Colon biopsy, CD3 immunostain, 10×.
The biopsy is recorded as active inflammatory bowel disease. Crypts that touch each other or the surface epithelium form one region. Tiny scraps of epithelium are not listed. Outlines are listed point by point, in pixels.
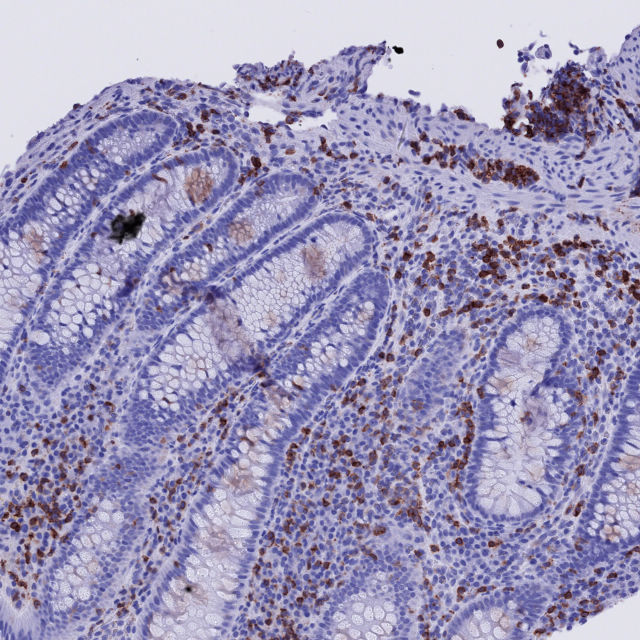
Epithelium:
(171, 117) (143, 111) (99, 128) (0, 225) (0, 392) (49, 274) (109, 190) (175, 141)
(363, 220) (320, 218) (211, 291) (158, 344) (129, 397) (122, 449) (93, 479) (41, 591) (23, 615) (0, 597) (0, 639) (71, 639) (106, 609) (145, 533) (141, 497) (168, 443) (227, 387) (261, 370) (270, 350) (368, 259) (377, 238)
(229, 150) (175, 157) (110, 203) (37, 312) (27, 356) (35, 389) (55, 389) (80, 368) (150, 266) (224, 196) (238, 174)
(316, 184) (298, 173) (277, 173) (237, 200) (162, 267) (141, 301) (138, 337) (145, 340) (161, 331) (207, 284) (302, 221) (318, 204)
(386, 275) (368, 271) (260, 383) (189, 510) (138, 639) (225, 638) (257, 560) (287, 446) (370, 352) (391, 296)
(461, 332) (455, 331) (444, 338) (438, 348) (410, 375) (402, 409) (416, 419) (423, 419) (432, 412) (460, 362) (466, 347) (466, 339)
(552, 307) (526, 309) (510, 323) (478, 385) (466, 499) (496, 523) (531, 521) (547, 510) (584, 421) (583, 392) (562, 368) (573, 328)
(639, 360) (627, 382) (611, 447) (570, 549) (557, 567) (567, 577) (639, 545)
(414, 550) (393, 541) (367, 551) (330, 595) (308, 639) (414, 639) (421, 593)
(547, 592) (538, 583) (525, 583) (481, 599) (454, 618) (443, 639) (529, 639) (546, 609)
Epithelium makes up about 40% of the tissue, in 10 regions, 6 cut by the border.